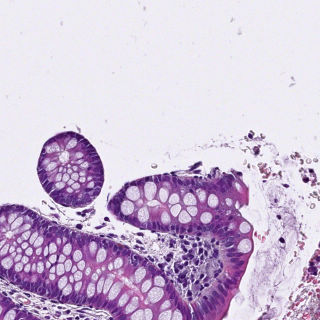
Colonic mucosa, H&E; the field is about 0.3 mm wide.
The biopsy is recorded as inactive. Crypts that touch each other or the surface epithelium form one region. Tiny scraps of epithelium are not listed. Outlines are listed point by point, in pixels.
Epithelium makes up about 60% of the tissue, in 3 regions, 2 cut by the border.
Epithelium:
249,188 237,172 215,179 161,173 127,183 109,203 118,220 143,231 218,242 223,271 193,302 182,298 163,270 129,247 74,230 21,204 0,207 0,276 25,291 104,310 114,319 224,319 254,251 255,231 240,211 249,203
60,132 44,144 37,174 41,185 55,202 65,207 82,208 100,194 105,171 89,140 74,131
0,291 0,319 40,319